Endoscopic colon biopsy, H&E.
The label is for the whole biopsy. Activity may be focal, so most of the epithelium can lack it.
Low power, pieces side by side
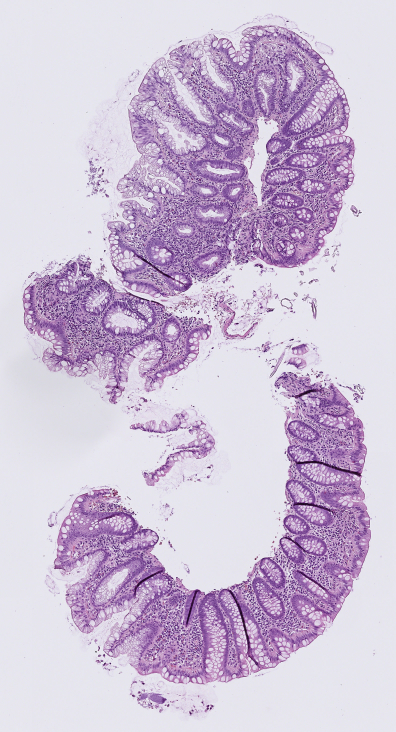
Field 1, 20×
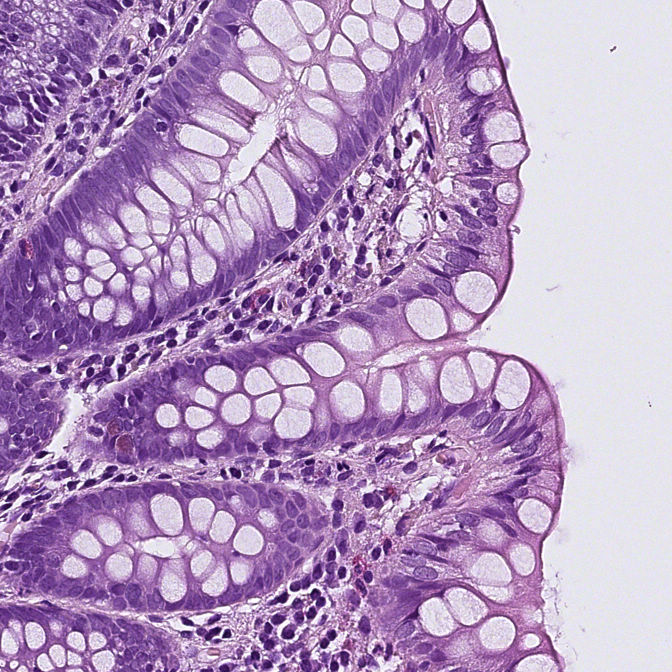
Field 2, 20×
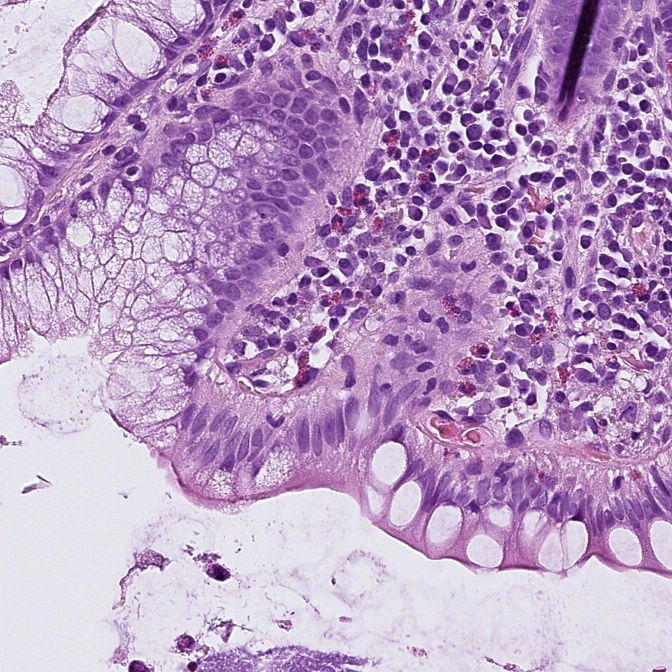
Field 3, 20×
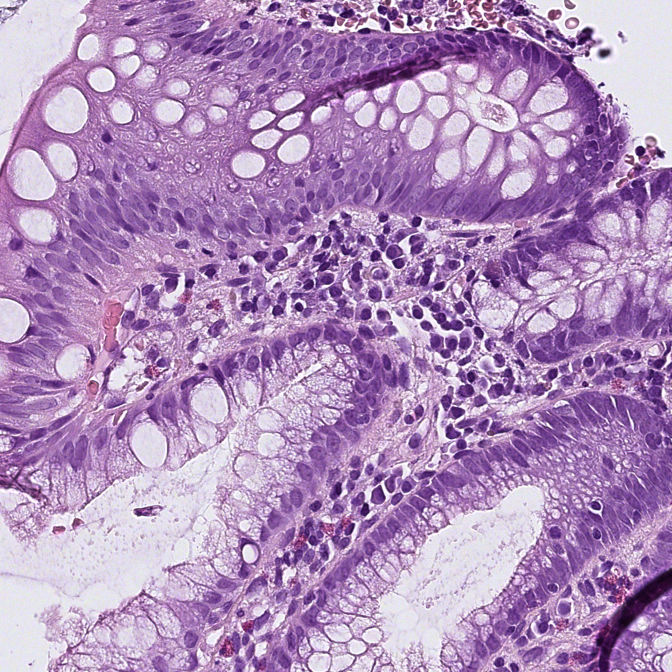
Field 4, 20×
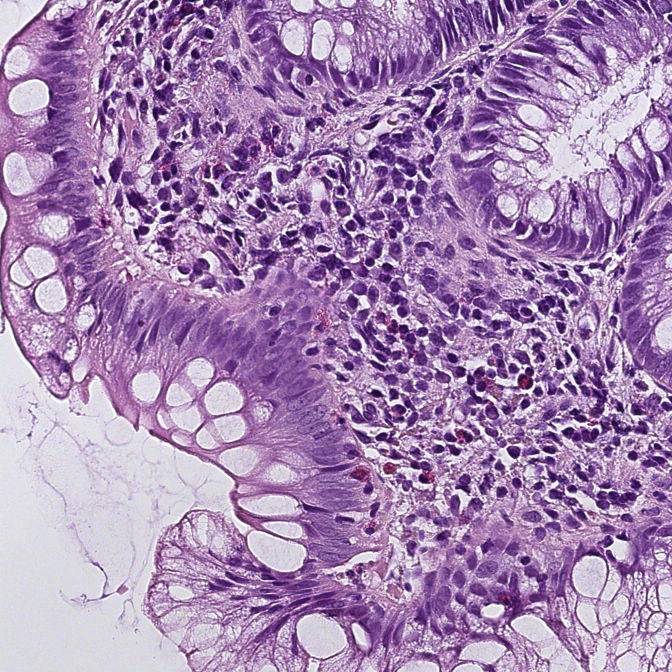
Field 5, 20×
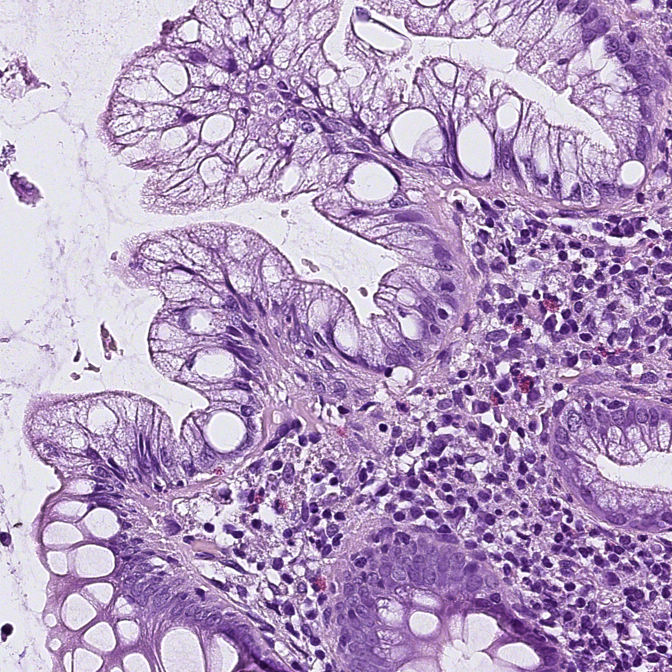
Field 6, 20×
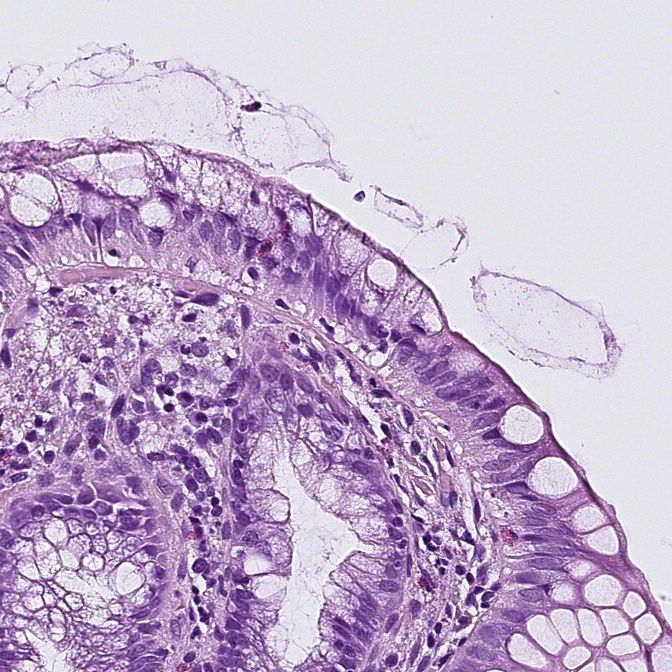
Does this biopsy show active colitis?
Colonic mucosa without active inflammation.